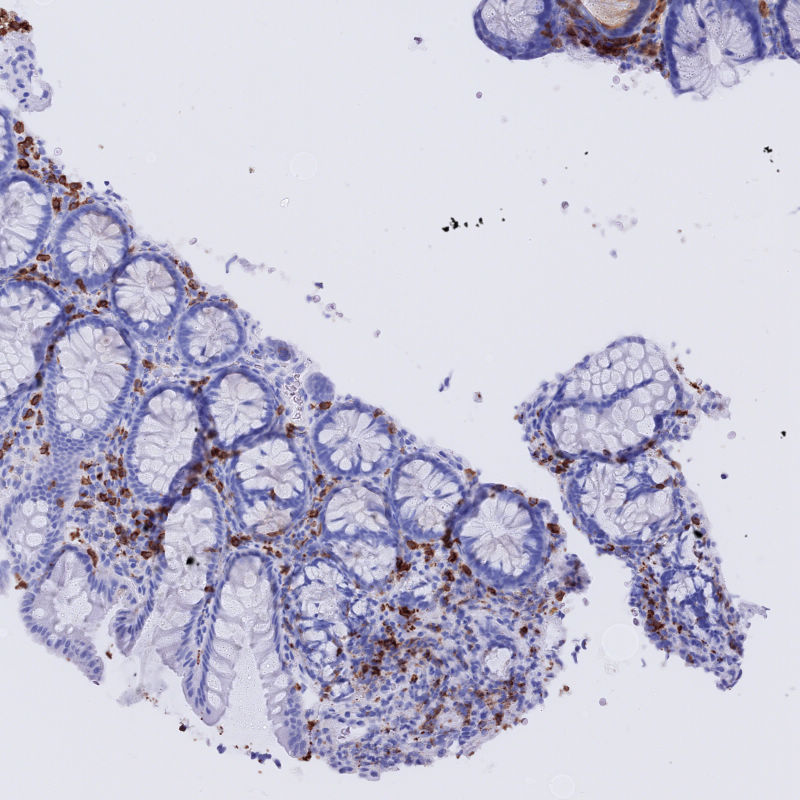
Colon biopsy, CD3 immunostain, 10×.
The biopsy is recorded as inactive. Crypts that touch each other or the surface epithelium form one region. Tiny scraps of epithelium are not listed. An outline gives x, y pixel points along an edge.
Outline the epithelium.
(0, 109) (0, 175) (10, 166) (15, 157) (14, 129) (8, 113)
(472, 15) (477, 38) (503, 58) (531, 61) (561, 48) (553, 0) (481, 0)
(562, 0) (563, 10) (568, 19) (579, 26) (588, 37) (606, 44) (618, 44) (631, 37) (640, 28) (656, 0)
(670, 1) (663, 50) (669, 82) (680, 94) (702, 94) (714, 80) (718, 65) (711, 60) (713, 45) (730, 70) (764, 57) (765, 42) (753, 0)
(780, 0) (775, 15) (781, 30) (782, 46) (788, 56) (799, 63) (799, 0)
(30, 175) (0, 180) (0, 277) (29, 264) (45, 246) (52, 224) (52, 198)
(72, 209) (53, 240) (56, 270) (66, 286) (81, 291) (107, 288) (116, 316) (143, 339) (161, 338) (177, 323) (176, 347) (195, 368) (207, 369) (237, 357) (247, 332) (234, 311) (206, 300) (181, 314) (184, 280) (169, 259) (135, 252) (130, 227) (114, 208) (86, 204)
(0, 288) (0, 431) (21, 398) (40, 390) (46, 434) (33, 480) (0, 502) (0, 547) (6, 551) (0, 596) (11, 586) (21, 591) (18, 613) (34, 641) (96, 685) (105, 679) (105, 663) (93, 635) (117, 606) (108, 630) (120, 653) (152, 649) (181, 678) (193, 712) (212, 725) (225, 718) (235, 667) (251, 654) (278, 744) (308, 761) (314, 748) (304, 690) (283, 642) (276, 570) (254, 549) (223, 560) (222, 505) (200, 476) (215, 446) (231, 456) (232, 511) (243, 531) (270, 543) (298, 525) (313, 489) (295, 439) (276, 422) (275, 390) (244, 367) (228, 367) (201, 390) (170, 382) (143, 398) (124, 455) (133, 493) (158, 511) (155, 562) (139, 599) (127, 582) (99, 569) (66, 538) (67, 508) (85, 457) (122, 417) (137, 376) (137, 349) (116, 322) (95, 315) (74, 320) (69, 307) (30, 276)
(312, 374) (306, 381) (306, 387) (312, 398) (318, 403) (330, 404) (335, 399) (335, 386) (319, 373)
(622, 337) (563, 375) (545, 413) (553, 451) (581, 462) (568, 504) (593, 538) (657, 545) (650, 560) (657, 584) (699, 634) (736, 659) (741, 652) (721, 623) (712, 571) (686, 522) (681, 478) (656, 448) (684, 407) (683, 384) (658, 347)
(531, 501) (501, 484) (467, 487) (445, 463) (420, 452) (398, 462) (386, 487) (364, 482) (331, 489) (319, 504) (322, 549) (290, 574) (284, 592) (286, 618) (312, 687) (334, 702) (352, 692) (352, 643) (371, 593) (386, 592) (398, 580) (404, 556) (399, 533) (427, 542) (454, 540) (476, 571) (514, 588) (533, 576) (545, 554) (544, 523)
(376, 407) (360, 400) (340, 403) (315, 424) (312, 444) (329, 474) (364, 477) (388, 467) (396, 449) (396, 430)
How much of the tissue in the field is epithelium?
About 60%.